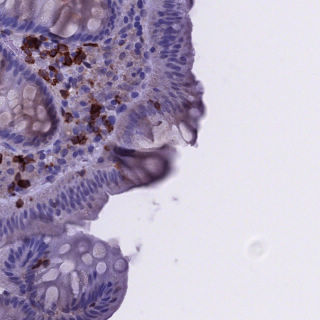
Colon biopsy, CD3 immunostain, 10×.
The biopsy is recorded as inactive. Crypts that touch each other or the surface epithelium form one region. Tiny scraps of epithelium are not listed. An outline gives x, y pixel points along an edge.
Epithelium:
0,41 0,138 30,149 45,146 59,127 55,95
194,0 150,0 152,78 103,156 27,200 0,205 0,319 107,319 120,308 127,259 84,230 112,196 164,180 178,147 198,139 205,101 193,71
0,0 0,26 68,43 98,42 118,19 114,0
Epithelium makes up about 65% of the tissue, in 3 regions, 3 cut by the border.